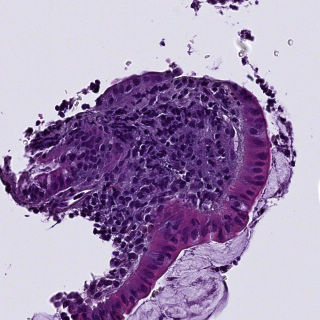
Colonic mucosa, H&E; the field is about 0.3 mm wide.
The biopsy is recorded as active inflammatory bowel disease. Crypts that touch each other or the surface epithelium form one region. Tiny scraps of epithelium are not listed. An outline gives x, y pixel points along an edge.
Epithelium:
124,146 113,141 89,120 80,119 52,149 39,155 19,175 12,171 12,159 7,155 0,166 0,179 16,203 33,205 66,188 94,180 115,164
251,92 237,84 231,86 241,113 243,153 239,174 228,194 208,212 179,203 161,206 151,218 149,247 137,269 95,307 86,305 78,294 70,294 64,308 72,319 123,319 150,294 184,250 224,243 246,226 267,184 272,162 269,126
182,72 176,68 164,72 149,71 141,75 133,75 110,86 95,101 95,107 99,111 107,110 124,97 136,93 142,88 173,81
Epithelium makes up about 30% of the tissue, in 3 regions, 2 cut by the border.